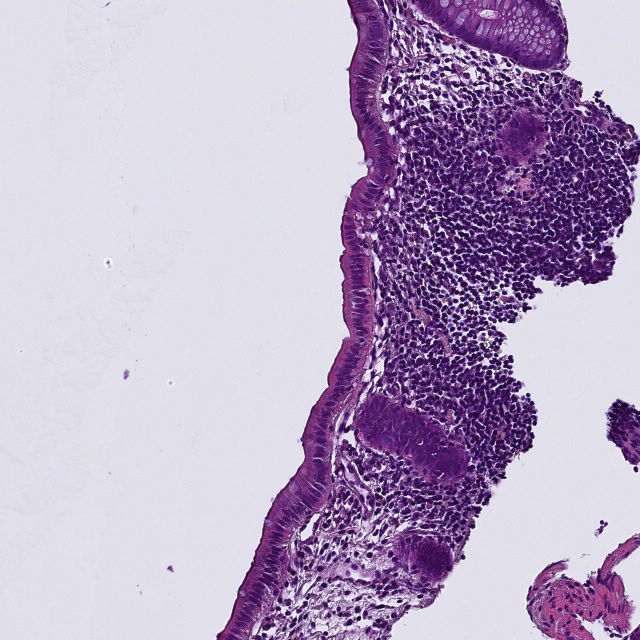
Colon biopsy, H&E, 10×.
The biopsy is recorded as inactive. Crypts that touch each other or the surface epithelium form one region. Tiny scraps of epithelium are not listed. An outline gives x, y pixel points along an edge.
Epithelium:
374,0 347,0 357,30 351,61 352,116 366,166 365,176 352,188 341,223 342,313 348,334 328,375 327,387 308,417 301,438 303,463 268,512 251,567 217,639 249,639 264,610 280,596 291,564 292,537 318,512 331,491 336,421 355,400 368,365 376,312 371,233 398,159 397,144 380,109 379,85 389,35
413,0 446,32 532,70 554,67 568,45 562,19 546,0
529,114 517,115 503,133 503,144 506,150 521,161 536,152 546,138 543,124
363,403 354,422 370,445 408,457 434,478 454,479 466,469 464,452 450,443 442,430 422,415 380,395
397,539 395,558 398,565 418,575 423,581 438,581 452,570 453,558 445,545 415,533 404,533
Epithelium makes up about 25% of the tissue, in 5 regions, 2 cut by the border.